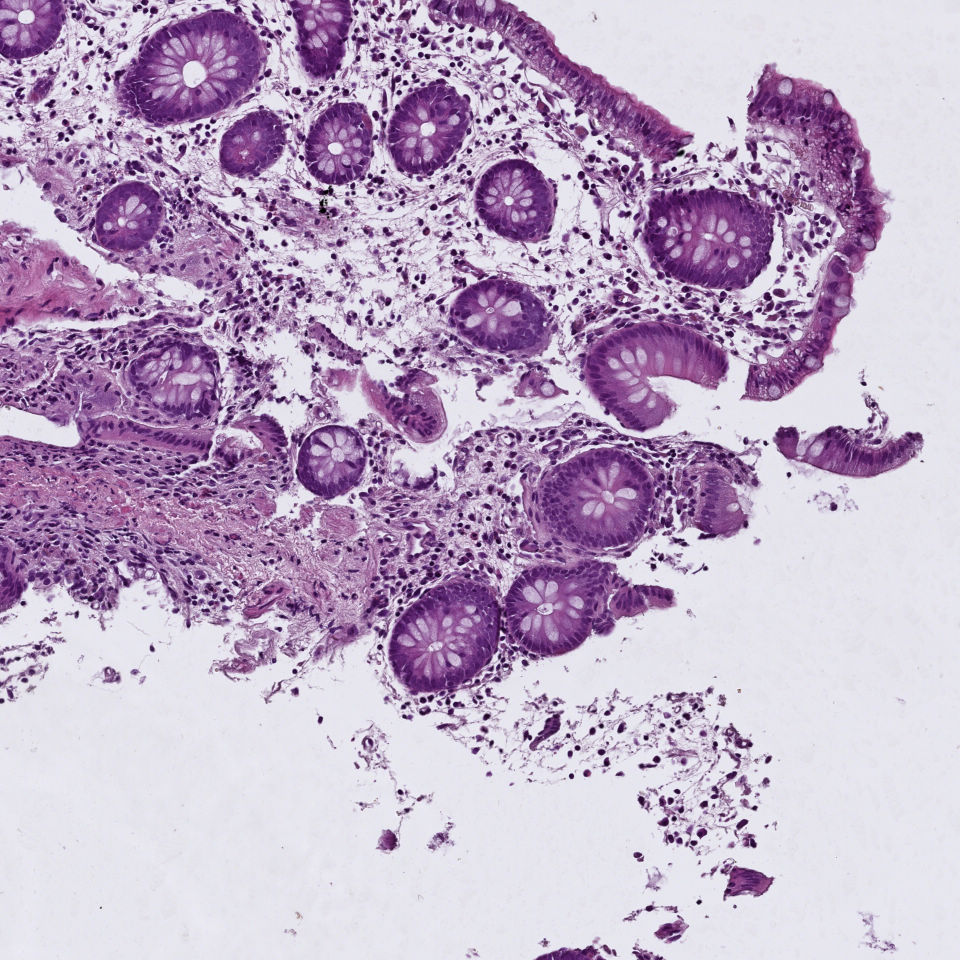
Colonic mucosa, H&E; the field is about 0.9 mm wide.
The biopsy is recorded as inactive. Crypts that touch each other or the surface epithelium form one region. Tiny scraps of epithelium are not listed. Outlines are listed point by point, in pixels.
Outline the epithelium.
(0, 0) (0, 53) (16, 60) (37, 56) (59, 37) (66, 18) (61, 0)
(261, 42) (242, 18) (225, 10) (170, 24) (143, 47) (115, 96) (130, 114) (158, 127) (209, 117) (253, 86) (262, 65); excluding (190, 62) (199, 63) (205, 71) (204, 80) (194, 87) (187, 85) (184, 79) (184, 67)
(276, 115) (265, 110) (250, 113) (229, 129) (220, 145) (220, 164) (227, 172) (240, 177) (258, 174) (280, 159) (288, 137)
(288, 0) (297, 27) (301, 65) (315, 79) (334, 74) (346, 52) (353, 19) (351, 0)
(357, 102) (337, 103) (309, 130) (305, 159) (313, 177) (321, 182) (343, 185) (364, 173) (371, 161) (374, 128) (365, 107)
(451, 87) (431, 84) (419, 88) (397, 107) (388, 129) (388, 149) (395, 164) (416, 175) (429, 174) (442, 167) (460, 148) (469, 122) (469, 108)
(422, 0) (435, 21) (462, 22) (495, 32) (536, 71) (558, 86) (580, 111) (612, 128) (654, 161) (663, 164) (674, 160) (693, 142) (691, 135) (586, 66) (560, 64) (559, 48) (549, 32) (509, 2)
(775, 72) (765, 73) (748, 95) (748, 116) (756, 124) (794, 136) (809, 150) (805, 164) (808, 185) (826, 205) (836, 209) (844, 232) (801, 338) (788, 343) (781, 355) (750, 366) (745, 392) (759, 402) (781, 399) (823, 367) (837, 327) (853, 303) (855, 276) (876, 248) (886, 217) (885, 199) (871, 174) (867, 150) (854, 120) (837, 97) (817, 84)
(142, 182) (126, 182) (103, 201) (95, 220) (96, 235) (103, 247) (133, 253) (145, 247) (157, 233) (165, 210) (158, 194)
(502, 161) (482, 177) (474, 196) (475, 209) (491, 231) (515, 242) (538, 242) (553, 223) (550, 189) (531, 163)
(655, 197) (642, 242) (651, 264) (670, 276) (740, 290) (771, 261) (775, 220) (763, 204) (715, 188)
(157, 342) (127, 373) (132, 390) (146, 404) (176, 421) (205, 423) (218, 404) (221, 367) (217, 354) (208, 346) (179, 339)
(367, 380) (363, 389) (374, 408) (412, 441) (434, 441) (444, 430) (444, 406) (434, 388) (434, 376) (413, 368) (391, 383)
(456, 300) (452, 320) (458, 331) (485, 350) (537, 354) (551, 340) (545, 306) (522, 283) (491, 278) (472, 285)
(517, 387) (519, 394) (523, 396) (544, 400) (551, 399) (561, 393) (560, 388) (553, 380) (539, 372) (524, 374) (520, 378)
(725, 352) (689, 329) (642, 322) (601, 341) (587, 358) (586, 383) (625, 427) (645, 432) (661, 425) (673, 407) (650, 379) (677, 378) (706, 388) (716, 386) (730, 367)
(76, 423) (76, 430) (85, 439) (140, 443) (180, 454) (197, 454) (232, 468) (243, 464) (270, 465) (287, 458) (286, 434) (277, 420) (266, 414) (248, 415) (234, 423) (236, 430) (251, 434) (247, 442) (238, 435) (217, 434) (209, 427) (148, 426) (109, 413)
(345, 425) (317, 429) (303, 443) (298, 455) (297, 476) (317, 496) (343, 495) (363, 477) (368, 451) (361, 435)
(611, 448) (582, 453) (542, 478) (535, 520) (544, 533) (590, 550) (641, 538) (654, 503) (651, 480) (635, 458)
(704, 462) (698, 470) (701, 492) (697, 527) (703, 540) (724, 538) (737, 532) (748, 518) (729, 474)
(775, 439) (780, 453) (790, 460) (856, 479) (896, 470) (914, 457) (923, 443) (920, 433) (908, 432) (881, 446) (866, 446) (837, 428) (805, 439) (796, 429) (788, 428)
(0, 539) (0, 611) (4, 611) (19, 602) (27, 584) (14, 567) (11, 548)
(675, 597) (657, 585) (631, 585) (614, 563) (598, 559) (528, 568) (514, 581) (503, 608) (490, 586) (456, 578) (431, 589) (402, 616) (388, 656) (407, 688) (450, 691) (491, 660) (503, 614) (520, 645) (555, 657) (592, 634) (610, 634) (622, 618) (669, 608)
(724, 894) (728, 897) (739, 895) (759, 896) (768, 890) (773, 880) (753, 869) (734, 867) (729, 873) (728, 885)
(537, 959) (596, 959) (586, 951) (569, 949) (553, 951) (549, 954) (540, 956)
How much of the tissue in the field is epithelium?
About 30%.